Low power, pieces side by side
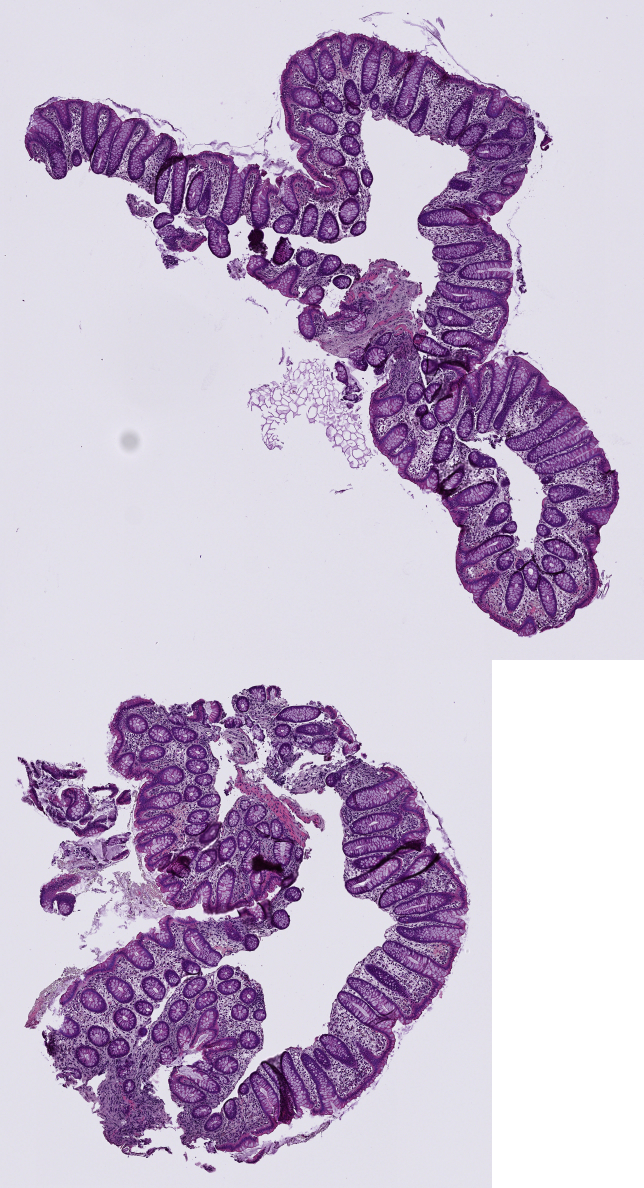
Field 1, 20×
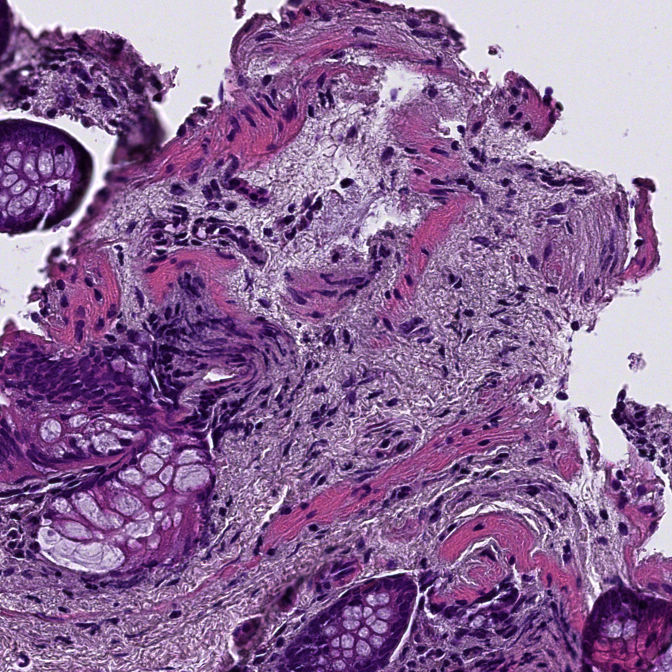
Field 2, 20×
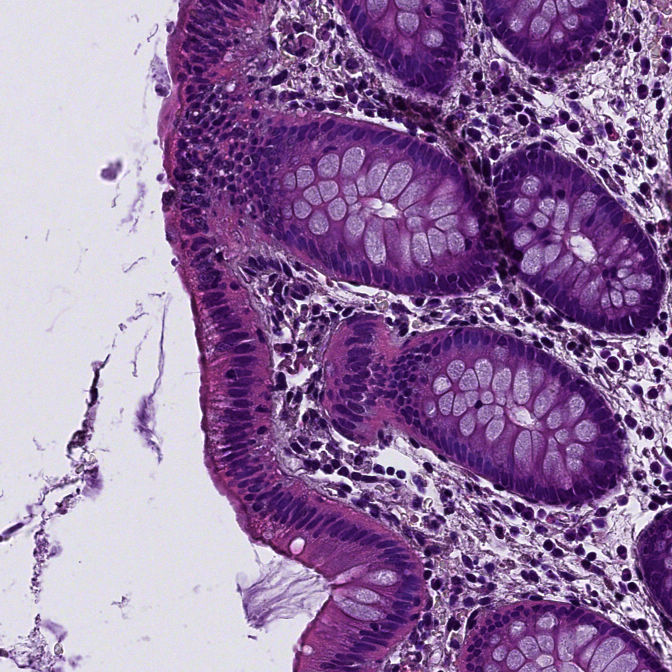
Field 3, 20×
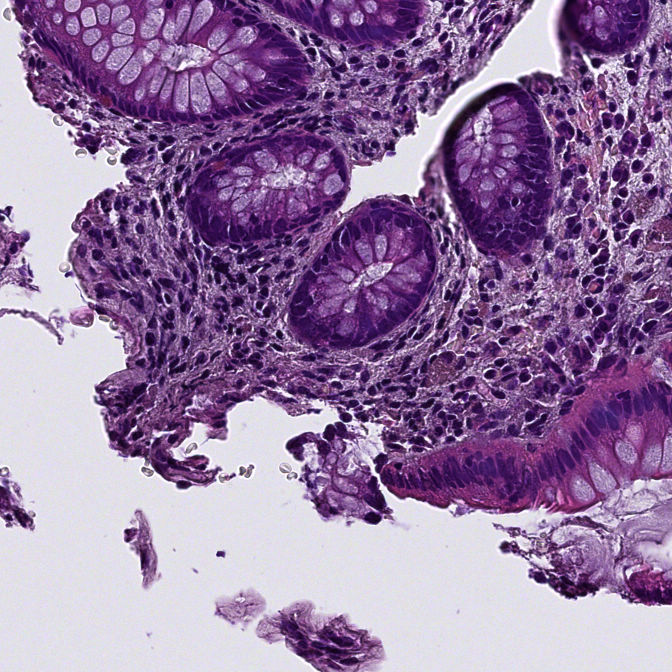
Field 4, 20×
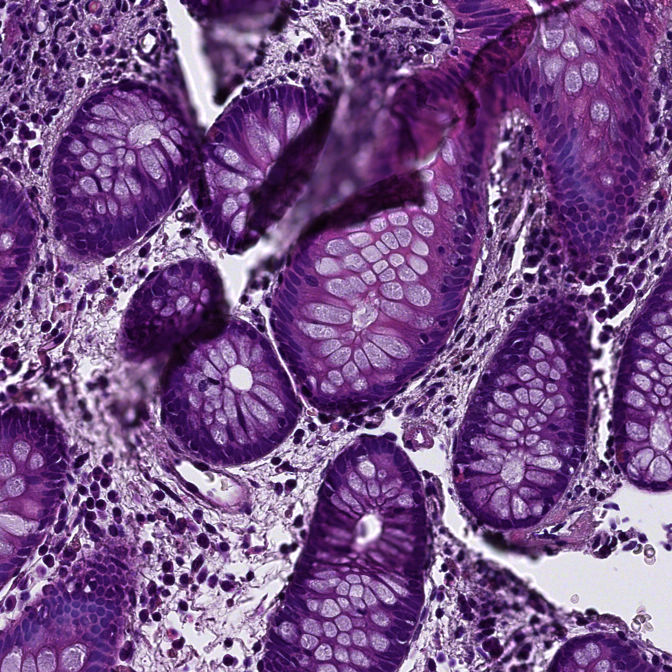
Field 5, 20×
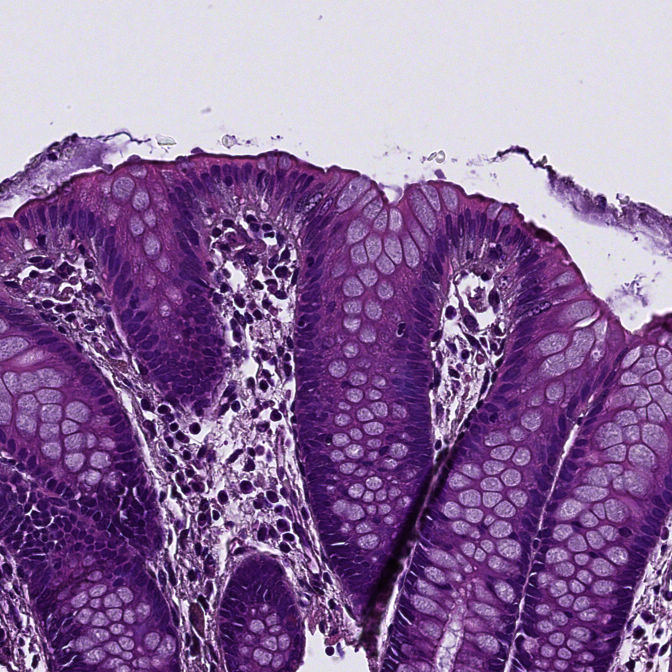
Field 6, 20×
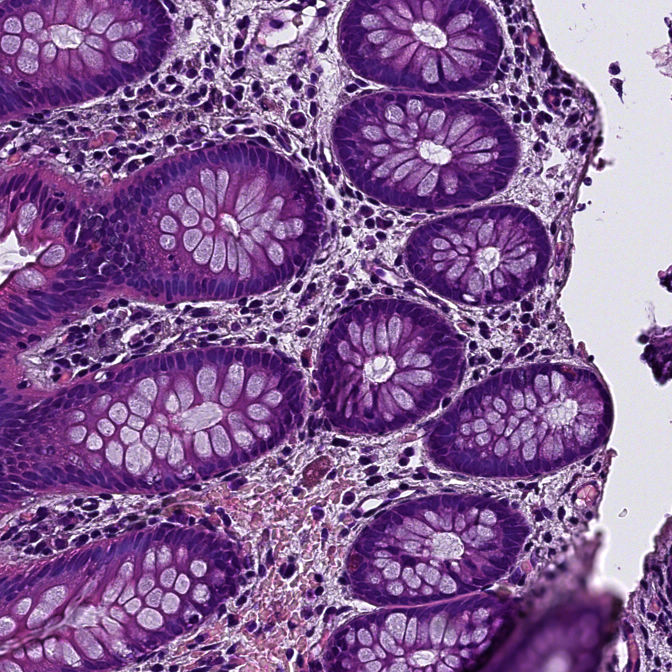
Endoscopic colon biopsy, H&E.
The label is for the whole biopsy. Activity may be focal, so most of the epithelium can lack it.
Colonic mucosa without active inflammation.